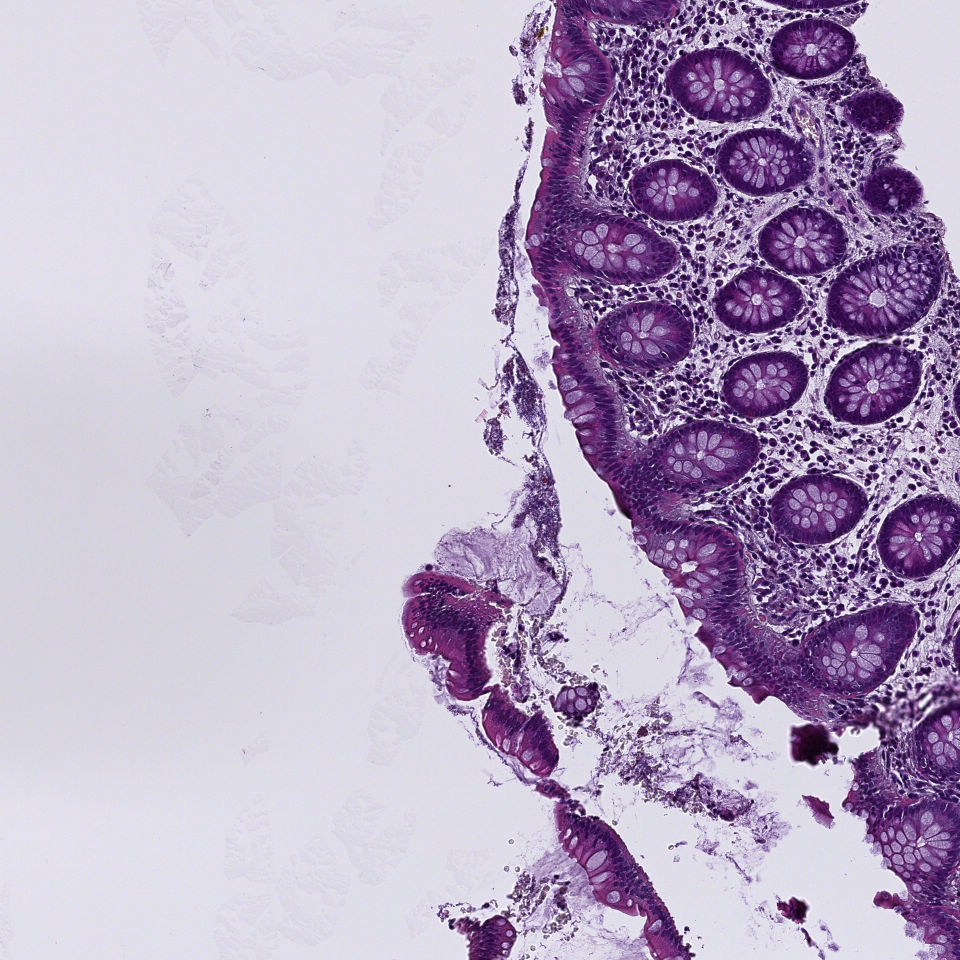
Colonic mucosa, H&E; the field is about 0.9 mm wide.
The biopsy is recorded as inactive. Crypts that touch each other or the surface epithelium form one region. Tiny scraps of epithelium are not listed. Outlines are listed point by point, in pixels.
Epithelium makes up about 45% of the tissue, in 20 regions, 7 cut by the border.
Epithelium:
557,0 548,53 556,68 543,73 541,95 548,127 525,247 535,280 532,289 547,311 556,342 552,368 565,415 584,457 610,488 641,549 677,591 684,617 700,623 698,638 731,684 758,701 777,698 808,724 841,724 857,714 867,694 897,667 916,633 912,610 890,603 823,624 800,644 762,626 752,614 740,541 714,524 693,521 678,508 678,501 688,494 725,487 748,472 759,454 757,439 721,422 694,420 639,450 595,359 597,351 618,366 666,369 690,351 692,324 675,308 649,301 624,306 590,330 569,295 574,277 601,278 616,285 648,283 677,263 672,243 626,217 596,208 583,192 582,169 593,117 603,109 615,81 591,36 590,23 663,21 673,16 678,2
667,75 667,84 683,107 700,120 735,123 760,115 773,95 760,69 728,48 686,54
762,0 777,6 800,11 838,8 860,0
851,33 828,19 795,21 773,39 770,47 773,64 783,74 799,80 828,77 852,59 856,41
847,106 849,121 856,128 871,133 889,131 903,113 898,102 882,93 864,93
632,181 637,204 664,222 702,217 713,209 719,198 709,177 678,159 654,162 640,170
721,148 718,168 724,178 755,197 790,191 806,182 816,166 808,148 777,129 740,132
759,237 762,256 774,267 797,277 812,276 835,267 848,247 840,221 818,207 793,207 783,212
940,255 926,246 893,245 860,260 832,286 829,315 844,332 888,337 915,325 938,296
874,172 861,188 862,198 874,212 895,217 906,214 919,203 923,191 910,172 900,168
757,267 735,277 715,299 719,319 732,330 750,335 786,325 804,303 793,282
801,358 790,352 763,352 739,361 724,377 726,401 738,414 755,419 792,407 809,379
913,354 887,344 849,354 833,371 826,390 835,417 866,426 901,412 922,381 921,364
860,486 831,474 796,478 771,502 772,521 794,541 812,546 828,543 860,522 868,506
942,495 918,497 888,516 878,537 878,547 889,569 916,579 931,575 957,552 959,506
415,575 404,589 402,616 412,647 447,663 447,687 453,697 468,703 485,699 481,710 485,732 501,752 534,776 537,791 554,802 557,839 577,863 595,899 644,919 642,934 654,959 693,959 649,877 619,836 604,822 586,816 552,778 559,768 560,753 548,720 520,710 496,683 490,683 487,636 491,626 502,618 502,609 513,602 499,591 447,573
598,689 594,684 566,686 551,699 551,704 566,718 581,721 596,709 600,697
862,754 854,763 842,807 865,820 871,842 907,890 904,899 882,892 873,902 909,922 935,950 935,959 959,959 959,910 953,894 959,810 939,799 899,800 875,752
959,701 930,714 912,736 912,759 928,776 959,779
510,920 503,915 496,915 484,922 468,924 465,931 469,941 470,959 506,959 517,938 517,932